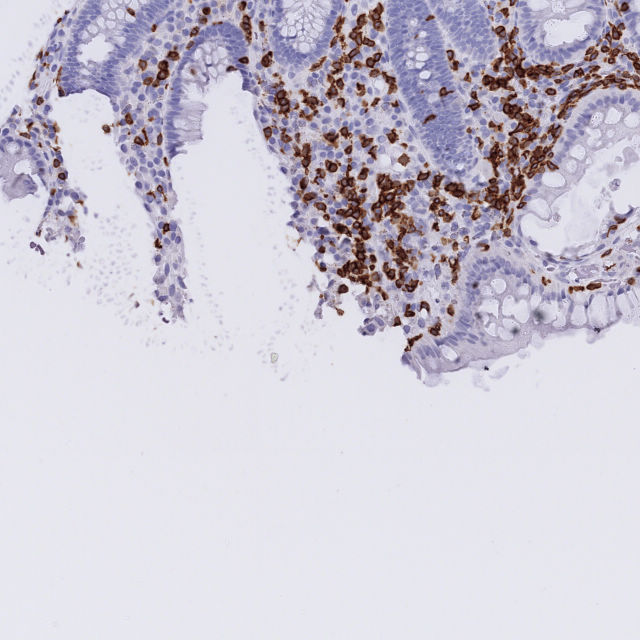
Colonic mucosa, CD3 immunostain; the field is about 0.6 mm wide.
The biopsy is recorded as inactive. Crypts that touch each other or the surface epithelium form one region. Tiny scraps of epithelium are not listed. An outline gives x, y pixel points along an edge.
Epithelium:
(185, 0) (87, 0) (72, 23) (55, 77) (58, 97) (91, 90) (119, 112) (133, 60) (164, 16); excluding (103, 36) (110, 48) (110, 51) (106, 54) (102, 61) (89, 59) (86, 63) (81, 62) (79, 59) (82, 54) (81, 47) (83, 45) (87, 45) (94, 38)
(229, 20) (216, 21) (198, 32) (181, 55) (171, 79) (164, 117) (164, 148) (170, 161) (187, 154) (185, 145) (203, 139) (203, 115) (207, 108) (203, 102) (190, 98) (191, 88) (205, 95) (213, 83) (231, 73) (239, 76) (244, 91) (252, 83) (247, 39) (240, 27)
(272, 0) (268, 33) (276, 63) (292, 72) (303, 72) (316, 65) (333, 43) (342, 0)
(387, 0) (389, 59) (419, 141) (442, 172) (469, 179) (479, 165) (475, 133) (446, 41) (486, 65) (498, 48) (483, 0)
(639, 94) (631, 90) (601, 92) (577, 111) (556, 150) (533, 173) (520, 199) (515, 227) (526, 250) (557, 265) (578, 261) (612, 243) (625, 224) (639, 220) (639, 205) (630, 204) (622, 213) (611, 204) (600, 223) (579, 237) (584, 240) (582, 243) (566, 245) (558, 254) (540, 250) (539, 242) (526, 235) (522, 226) (527, 215) (549, 227) (556, 226) (561, 219) (556, 201) (580, 183) (591, 160) (603, 149) (625, 139) (630, 144) (616, 158) (617, 162) (628, 170) (639, 161)
(515, 17) (526, 51) (541, 64) (564, 66) (582, 55) (597, 39) (606, 20) (606, 0) (517, 0); excluding (590, 14) (591, 20) (584, 26) (586, 34) (582, 39) (575, 39) (571, 43) (557, 46) (550, 44) (544, 28) (546, 23) (550, 24) (553, 20) (568, 21) (574, 13) (581, 11)
(616, 0) (629, 39) (639, 51) (639, 0)
(1, 136) (0, 190) (9, 200) (36, 196) (39, 188) (49, 180) (49, 165) (42, 151) (25, 137)
(400, 362) (419, 380) (518, 354) (536, 336) (599, 336) (639, 315) (639, 268) (622, 282) (563, 286) (504, 245) (474, 248) (453, 282) (446, 317) (409, 338)
Epithelium makes up about 40% of the tissue, in 9 regions, 8 cut by the border.